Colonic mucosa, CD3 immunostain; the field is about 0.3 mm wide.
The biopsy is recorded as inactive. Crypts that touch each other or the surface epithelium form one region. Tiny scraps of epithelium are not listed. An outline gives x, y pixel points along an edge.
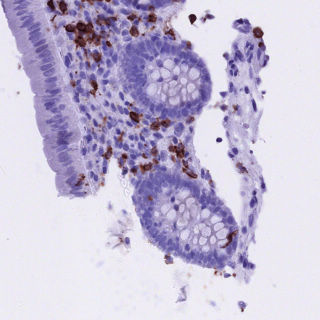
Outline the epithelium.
(0, 0) (29, 79) (36, 125) (56, 189) (70, 199) (85, 198) (89, 187) (79, 146) (81, 131) (42, 0)
(118, 0) (128, 6) (143, 11) (162, 9) (184, 0)
(125, 47) (122, 83) (135, 102) (162, 118) (186, 119) (200, 113) (210, 98) (212, 79) (204, 61) (187, 45) (152, 35)
(137, 183) (133, 204) (144, 234) (155, 246) (207, 269) (228, 264) (238, 246) (239, 230) (219, 197) (171, 170) (156, 170)
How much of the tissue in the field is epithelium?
About 40%.